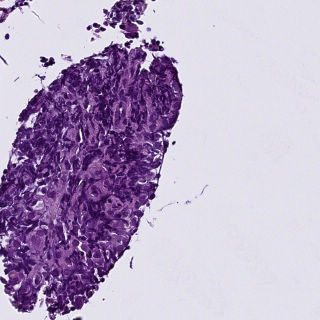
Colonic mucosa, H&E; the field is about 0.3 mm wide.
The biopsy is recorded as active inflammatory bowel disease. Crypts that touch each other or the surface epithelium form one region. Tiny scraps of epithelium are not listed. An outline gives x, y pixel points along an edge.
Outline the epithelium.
There is no epithelium in this field.